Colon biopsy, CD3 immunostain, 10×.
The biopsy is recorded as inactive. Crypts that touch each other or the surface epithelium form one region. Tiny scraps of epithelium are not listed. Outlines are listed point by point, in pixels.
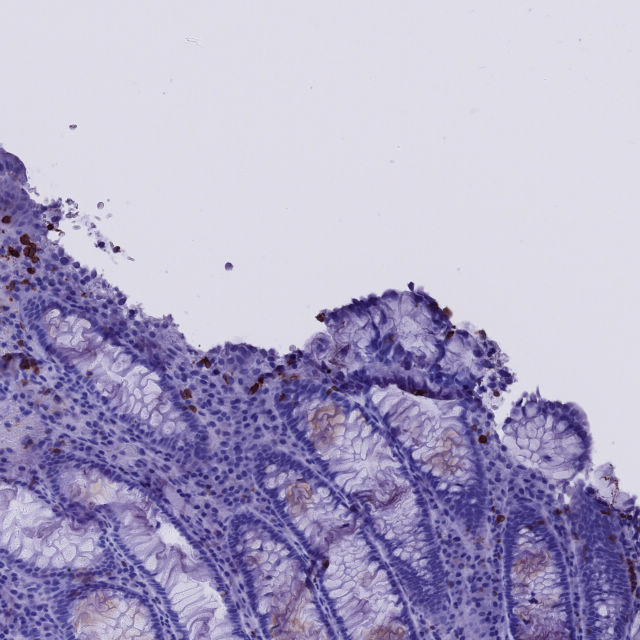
Epithelium:
(0, 149) (0, 224) (10, 227) (31, 225) (38, 220) (39, 213) (25, 190) (25, 167) (13, 155)
(25, 301) (21, 310) (38, 344) (112, 417) (183, 467) (209, 465) (211, 436) (163, 360) (135, 352) (86, 309) (40, 295)
(411, 291) (337, 309) (305, 346) (356, 402) (304, 377) (277, 387) (279, 415) (323, 476) (271, 443) (251, 458) (257, 486) (314, 559) (343, 639) (419, 639) (393, 568) (415, 606) (439, 625) (449, 620) (448, 577) (410, 469) (474, 544) (487, 529) (487, 475) (469, 417) (484, 356) (433, 300)
(0, 475) (0, 558) (46, 585) (66, 639) (166, 639) (146, 597) (104, 580) (118, 561) (103, 517) (179, 639) (251, 639) (218, 567) (153, 489) (50, 438) (32, 442) (27, 454) (65, 512) (32, 484)
(521, 401) (502, 427) (503, 452) (515, 464) (543, 473) (567, 490) (591, 462) (591, 436) (584, 416) (568, 404) (535, 397)
(520, 505) (510, 513) (504, 533) (505, 598) (512, 638) (576, 639) (563, 551) (542, 514) (531, 505)
(580, 482) (569, 506) (579, 543) (585, 638) (625, 639) (635, 581) (620, 547) (621, 528) (596, 490)
(229, 526) (229, 551) (266, 638) (338, 639) (319, 602) (305, 557) (256, 515) (241, 512)
Epithelium makes up about 65% of the tissue, in 8 regions, 6 cut by the border.